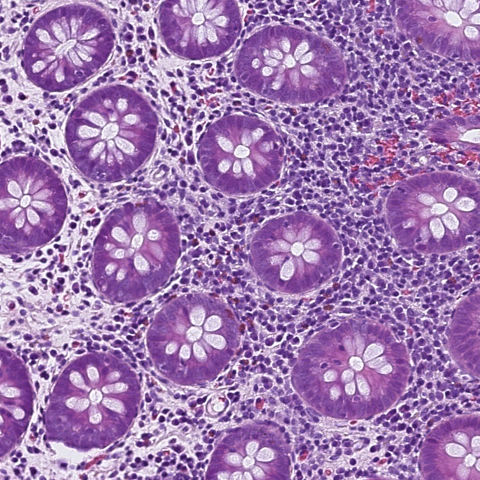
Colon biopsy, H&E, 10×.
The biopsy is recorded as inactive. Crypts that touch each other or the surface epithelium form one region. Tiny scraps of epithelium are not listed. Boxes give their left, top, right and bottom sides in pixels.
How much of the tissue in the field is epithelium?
About 40%.
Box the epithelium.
left=22, top=3, right=115, bottom=93
left=65, top=84, right=159, bottom=184
left=159, top=0, right=242, bottom=61
left=198, top=115, right=284, bottom=196
left=235, top=25, right=347, bottom=105
left=396, top=0, right=479, bottom=63
left=429, top=112, right=479, bottom=157
left=0, top=157, right=69, bottom=255
left=92, top=200, right=181, bottom=303
left=251, top=212, right=342, bottom=295
left=387, top=172, right=479, bottom=254
left=0, top=346, right=36, bottom=461
left=45, top=353, right=142, bottom=452
left=147, top=292, right=240, bottom=386
left=292, top=319, right=411, bottom=421
left=448, top=293, right=479, bottom=377
left=206, top=425, right=292, bottom=479
left=421, top=415, right=479, bottom=479